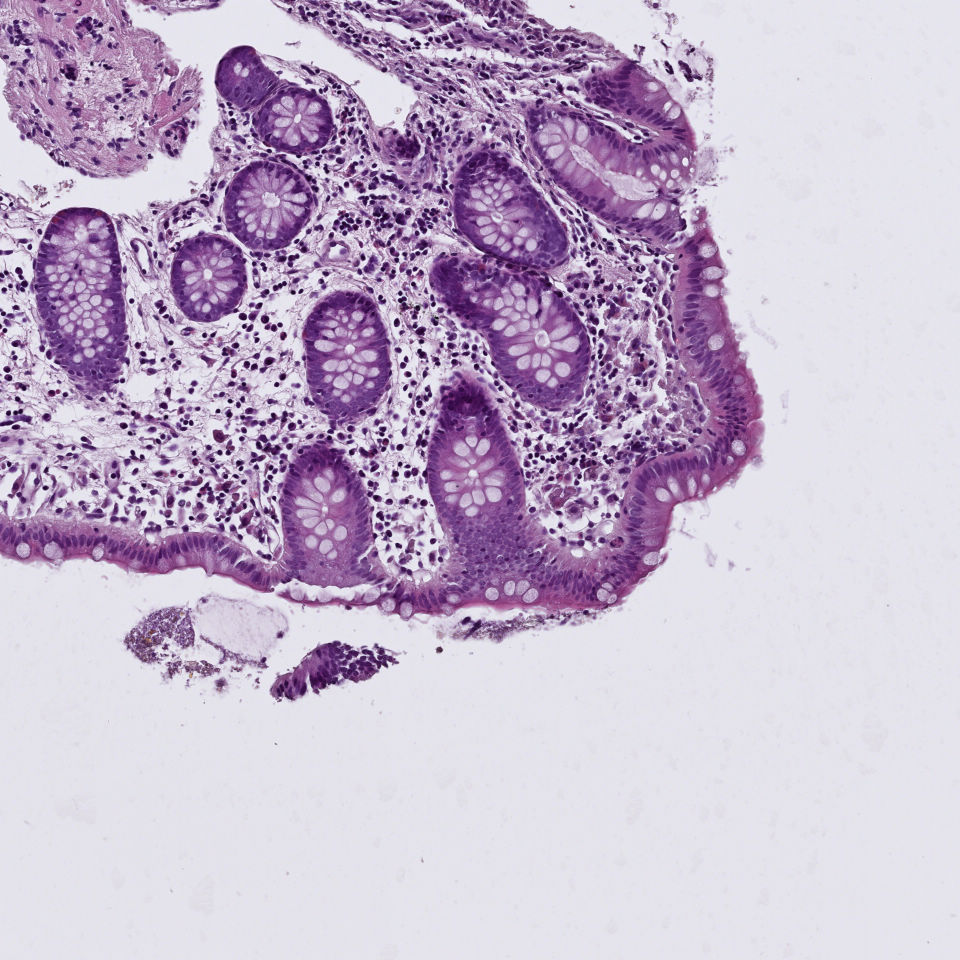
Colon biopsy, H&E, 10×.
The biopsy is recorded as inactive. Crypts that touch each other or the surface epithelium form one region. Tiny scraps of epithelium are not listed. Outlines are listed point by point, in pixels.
Epithelium:
682,106 663,82 626,59 589,76 582,89 595,105 654,130 655,139 635,143 558,104 532,102 525,113 529,142 560,188 600,219 666,246 680,264 673,309 677,343 709,410 708,424 695,448 658,458 634,475 612,544 576,556 547,536 527,513 524,475 500,412 483,386 465,378 443,396 425,478 449,543 446,565 427,582 382,562 373,548 363,483 339,450 321,444 298,452 282,485 284,552 273,565 213,532 150,540 111,526 0,512 0,553 25,564 90,560 151,575 200,568 302,608 375,607 406,621 471,607 581,612 618,605 657,568 675,507 703,500 735,478 764,431 761,399 729,322 728,273 705,213 686,219 682,211 698,165 697,141
219,62 218,92 238,108 253,112 253,123 268,146 304,155 328,142 335,126 333,113 316,92 280,78 249,46 232,49
71,207 53,218 40,243 35,300 57,363 101,393 122,373 130,339 119,240 105,212
200,234 179,249 172,264 170,284 177,305 186,317 198,323 211,323 236,308 247,290 249,278 239,247 220,235
257,161 235,177 226,192 223,210 226,224 242,243 254,250 273,251 286,246 302,231 314,211 316,199 301,176 277,162
383,149 384,153 391,158 407,160 413,159 419,153 421,147 417,140 412,137 395,136
482,149 457,172 454,219 476,248 515,272 454,257 432,269 430,284 484,335 503,380 530,404 556,410 580,396 592,361 584,325 551,282 569,237 522,170
345,290 325,297 312,310 302,340 317,407 334,418 355,419 380,401 393,366 377,306 366,295
393,659 381,647 355,648 336,639 317,647 291,673 282,676 273,689 278,696 294,699 345,681 367,680
Epithelium makes up about 40% of the tissue, in 9 regions, 1 cut by the border.